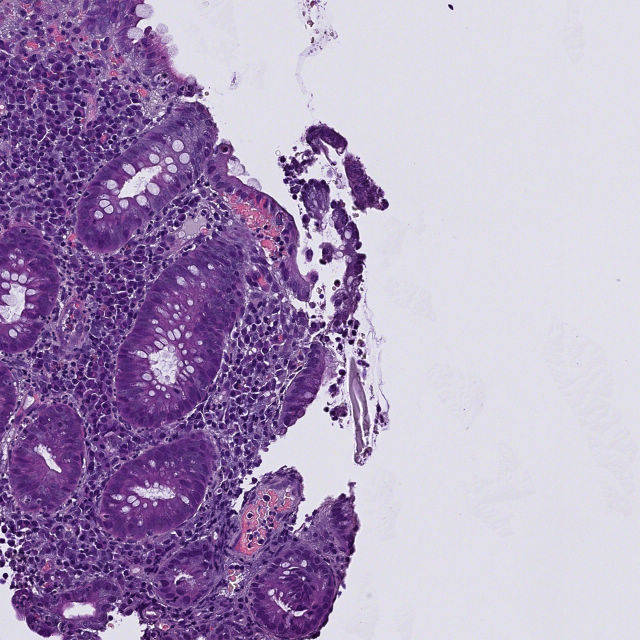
Colon biopsy, H&E, 10×.
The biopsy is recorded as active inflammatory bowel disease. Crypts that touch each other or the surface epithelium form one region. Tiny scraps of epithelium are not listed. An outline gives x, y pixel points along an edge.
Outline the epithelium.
78,206 79,238 93,250 110,252 205,172 219,193 253,208 275,225 285,243 281,277 299,300 311,298 316,279 312,273 304,276 299,270 300,236 293,217 272,197 232,172 233,149 228,142 219,140 213,117 198,102 178,107 161,125 106,166; excluding 159,169 159,171 145,184 144,188 142,190 137,192 132,196 125,196 124,197 120,196 120,193 124,185 129,182 138,173 143,170 151,170 153,168 158,168
90,0 84,20 87,30 100,35 112,33 121,53 141,69 153,87 177,99 203,94 204,87 195,76 174,69 160,36 149,26 138,26 145,18 140,12 145,0
310,128 305,140 315,153 325,151 328,146 332,146 344,156 344,167 356,207 361,211 368,208 385,210 388,207 388,202 384,193 370,180 362,164 347,150 346,140 326,126
26,226 0,240 0,350 13,354 35,343 59,292 54,258
231,242 209,239 149,290 118,356 117,407 132,425 172,423 206,396 245,301 245,255
311,179 300,191 300,199 307,212 305,216 308,220 315,219 317,225 321,225 323,214 329,213 340,240 337,246 330,242 325,242 321,245 322,258 320,263 329,265 333,261 343,261 345,264 343,288 332,298 336,309 332,323 337,327 354,328 359,323 352,319 351,316 357,310 361,300 361,294 358,289 363,281 366,256 360,251 359,231 345,204 341,200 330,198 328,183 324,180
0,360 0,441 7,429 17,400 14,380 8,368
319,342 315,342 306,353 305,364 283,401 281,424 285,428 292,427 306,413 324,382 328,351
64,405 47,408 26,428 9,459 12,489 24,509 36,514 60,506 81,475 83,426
206,436 194,433 125,464 103,495 104,527 139,539 175,528 194,514 214,467 214,447
340,499 328,512 326,525 342,547 347,549 354,544 359,521 354,506 347,500
117,589 104,579 95,579 72,591 43,596 21,588 13,595 11,606 16,619 37,635 102,639 100,634 113,619 110,613 115,608
219,548 200,542 176,554 156,577 161,598 178,608 200,602 212,590 223,570 224,555
231,634 220,623 205,622 174,629 159,639 231,639
306,546 292,546 263,561 250,585 256,619 278,637 308,635 327,619 334,605 333,571
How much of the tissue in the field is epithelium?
About 40%.